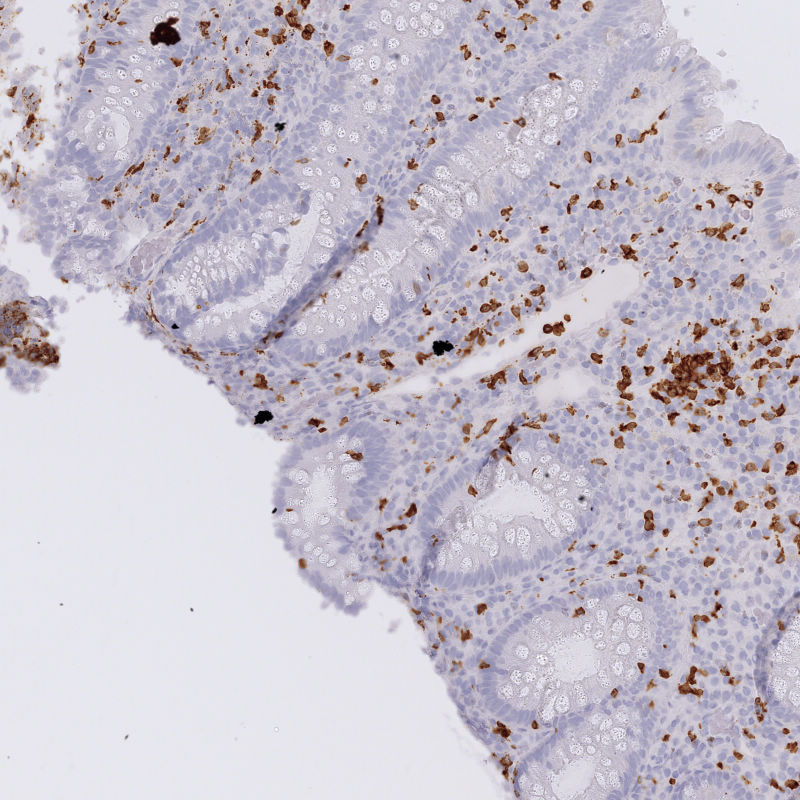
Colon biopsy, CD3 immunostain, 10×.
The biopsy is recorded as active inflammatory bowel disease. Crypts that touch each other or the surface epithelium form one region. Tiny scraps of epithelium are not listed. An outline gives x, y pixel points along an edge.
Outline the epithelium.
(14, 0) (0, 0) (0, 82) (8, 78) (8, 67) (21, 56) (15, 50) (22, 34) (12, 24)
(203, 0) (130, 0) (89, 43) (48, 168) (22, 186) (29, 240) (64, 284) (90, 291) (119, 269) (127, 226) (116, 196) (162, 133)
(148, 295) (156, 322) (198, 349) (268, 337) (304, 367) (347, 355) (414, 311) (544, 186) (634, 74) (680, 89) (666, 134) (680, 163) (711, 174) (741, 167) (758, 185) (765, 240) (799, 267) (798, 159) (756, 123) (722, 124) (715, 93) (735, 81) (721, 81) (663, 24) (662, 0) (601, 0) (586, 29) (445, 136) (349, 246) (389, 155) (484, 1) (360, 0) (340, 17) (318, 97) (264, 180) (183, 241); excluding (314, 211) (315, 220) (310, 225) (308, 231) (309, 236) (307, 239) (307, 244) (299, 255) (300, 261) (296, 266) (297, 270) (293, 275) (293, 278) (297, 285) (293, 287) (290, 293) (286, 296) (277, 293) (265, 302) (258, 303) (252, 307) (245, 307) (239, 309) (238, 305) (242, 300) (252, 298) (255, 295) (264, 291) (267, 281) (271, 280) (273, 277) (281, 277) (285, 274) (287, 267) (290, 263) (290, 254) (292, 250) (292, 239) (290, 230) (294, 227) (299, 226) (305, 219) (309, 217) (309, 213) (311, 211)
(376, 418) (348, 418) (293, 444) (271, 499) (275, 536) (302, 577) (353, 617) (366, 605) (360, 585) (380, 581) (359, 528) (400, 465) (397, 434)
(609, 465) (541, 430) (496, 440) (426, 496) (416, 526) (418, 580) (448, 593) (479, 593) (550, 567) (588, 536) (612, 500); excluding (482, 510) (485, 507) (486, 502) (501, 489) (511, 488) (515, 490) (529, 491) (537, 497) (542, 504) (541, 510) (543, 513) (539, 517) (535, 515) (534, 511) (530, 513) (516, 513) (513, 515) (496, 517) (490, 513) (483, 512)
(664, 584) (624, 577) (551, 595) (491, 642) (477, 666) (481, 704) (541, 735) (511, 775) (514, 799) (629, 797) (660, 736) (654, 695) (684, 649) (684, 613); excluding (590, 643) (593, 659) (592, 668) (595, 671) (594, 672) (591, 672) (589, 668) (578, 673) (572, 671) (571, 674) (574, 676) (572, 678) (567, 675) (568, 671) (563, 665) (561, 670) (556, 666) (558, 658) (562, 657) (567, 658) (569, 656) (574, 658) (578, 654) (577, 653) (573, 654) (571, 652) (569, 653) (564, 652) (562, 654) (560, 653) (564, 649) (570, 649) (570, 645) (572, 643) (579, 641) (585, 641) (588, 644)
(797, 588) (785, 601) (777, 622) (761, 631) (754, 652) (753, 680) (768, 714) (780, 723) (799, 727)
(670, 799) (757, 798) (750, 784) (736, 772) (723, 767) (710, 767) (686, 776) (675, 787)
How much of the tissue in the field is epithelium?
About 45%.